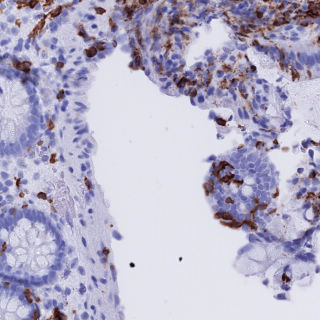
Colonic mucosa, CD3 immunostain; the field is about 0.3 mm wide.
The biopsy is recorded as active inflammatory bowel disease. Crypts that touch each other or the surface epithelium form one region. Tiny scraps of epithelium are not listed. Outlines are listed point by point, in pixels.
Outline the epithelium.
0,65 0,159 17,160 41,138 44,109 35,79
252,43 252,49 263,65 295,85 319,81 319,43 281,45 257,40
40,209 14,207 0,217 0,319 42,319 34,292 56,283 67,264 69,243
238,145 211,168 206,195 215,218 246,231 235,257 245,262 246,276 272,271 285,292 316,271 319,204 298,196 279,206 280,173 264,146
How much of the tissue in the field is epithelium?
About 30%.